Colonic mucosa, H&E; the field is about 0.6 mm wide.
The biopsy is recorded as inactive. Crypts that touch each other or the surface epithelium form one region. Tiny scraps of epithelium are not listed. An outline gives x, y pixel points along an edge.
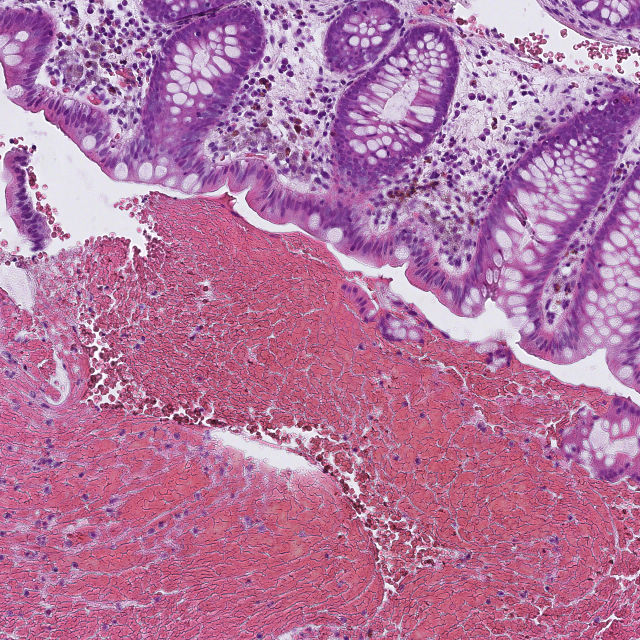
Epithelium makes up about 25% of the tissue, in 5 regions, 3 cut by the border.
Epithelium:
(0, 6) (0, 63) (11, 101) (42, 112) (111, 179) (187, 196) (223, 188) (244, 192) (262, 218) (293, 224) (321, 247) (330, 244) (379, 268) (403, 267) (412, 285) (458, 316) (479, 316) (490, 299) (507, 319) (522, 321) (519, 344) (528, 354) (570, 365) (604, 349) (613, 376) (639, 394) (639, 165) (588, 248) (569, 311) (552, 327) (543, 311) (548, 279) (602, 197) (626, 131) (639, 119) (638, 96) (612, 94) (537, 142) (503, 180) (469, 268) (453, 274) (421, 226) (391, 224) (381, 232) (365, 209) (381, 183) (427, 151) (448, 114) (461, 55) (442, 26) (411, 28) (383, 57) (401, 25) (390, 3) (358, 1) (329, 27) (323, 52) (331, 70) (374, 66) (338, 102) (333, 190) (315, 194) (285, 185) (258, 159) (218, 163) (206, 154) (211, 131) (266, 47) (256, 12) (226, 8) (239, 0) (142, 0) (152, 19) (188, 24) (163, 44) (140, 130) (125, 142) (104, 112) (36, 81) (54, 44) (52, 18); excluding (407, 101) (408, 105) (404, 108) (404, 111) (399, 119) (381, 117) (388, 100) (395, 95) (400, 94)
(570, 0) (584, 17) (610, 29) (639, 27) (639, 0)
(15, 149) (4, 159) (2, 177) (5, 182) (6, 210) (17, 231) (29, 245) (29, 250) (37, 257) (45, 250) (50, 232) (45, 219) (35, 209) (27, 188) (29, 155) (24, 148)
(337, 287) (337, 292) (368, 329) (384, 341) (411, 349) (424, 346) (431, 337) (432, 330) (423, 321) (401, 310) (375, 302) (352, 280) (344, 280)
(615, 394) (578, 415) (559, 448) (606, 483) (625, 481) (639, 489) (639, 406)